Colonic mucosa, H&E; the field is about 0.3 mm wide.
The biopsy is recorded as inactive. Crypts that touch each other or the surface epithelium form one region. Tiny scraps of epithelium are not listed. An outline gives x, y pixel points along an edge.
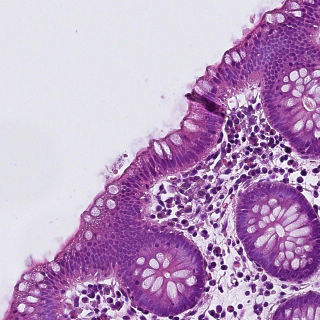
Epithelium:
319,0 287,0 206,70 179,126 106,185 80,217 79,240 22,275 3,319 71,319 66,293 92,280 115,279 135,305 160,317 198,303 207,280 203,255 149,219 152,189 209,152 229,100 252,86 271,125 299,154 319,159
260,182 239,198 237,234 249,258 268,274 286,282 306,281 319,270 318,215 296,188
319,293 311,291 287,300 271,319 319,319
Epithelium makes up about 60% of the tissue, in 3 regions, 3 cut by the border.